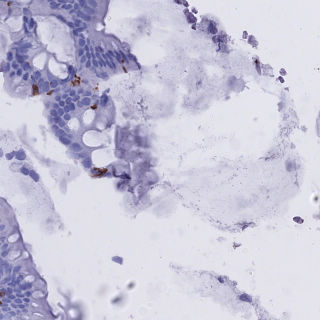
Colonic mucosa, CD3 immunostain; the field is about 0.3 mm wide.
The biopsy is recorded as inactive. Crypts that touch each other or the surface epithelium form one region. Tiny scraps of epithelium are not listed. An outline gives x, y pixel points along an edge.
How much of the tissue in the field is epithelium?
About 45%.
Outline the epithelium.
(0, 0) (5, 91) (40, 98) (51, 134) (91, 178) (144, 200) (161, 181) (153, 135) (143, 123) (121, 123) (102, 88) (143, 70) (133, 45) (107, 27) (111, 0)
(0, 193) (0, 319) (87, 319) (81, 303) (49, 300) (48, 281) (14, 207)